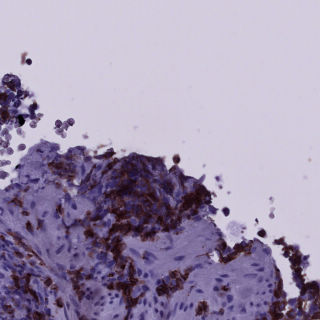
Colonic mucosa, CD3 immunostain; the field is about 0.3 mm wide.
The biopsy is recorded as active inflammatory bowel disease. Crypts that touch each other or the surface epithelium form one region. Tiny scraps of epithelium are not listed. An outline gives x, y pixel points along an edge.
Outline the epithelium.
There is no epithelium in this field.